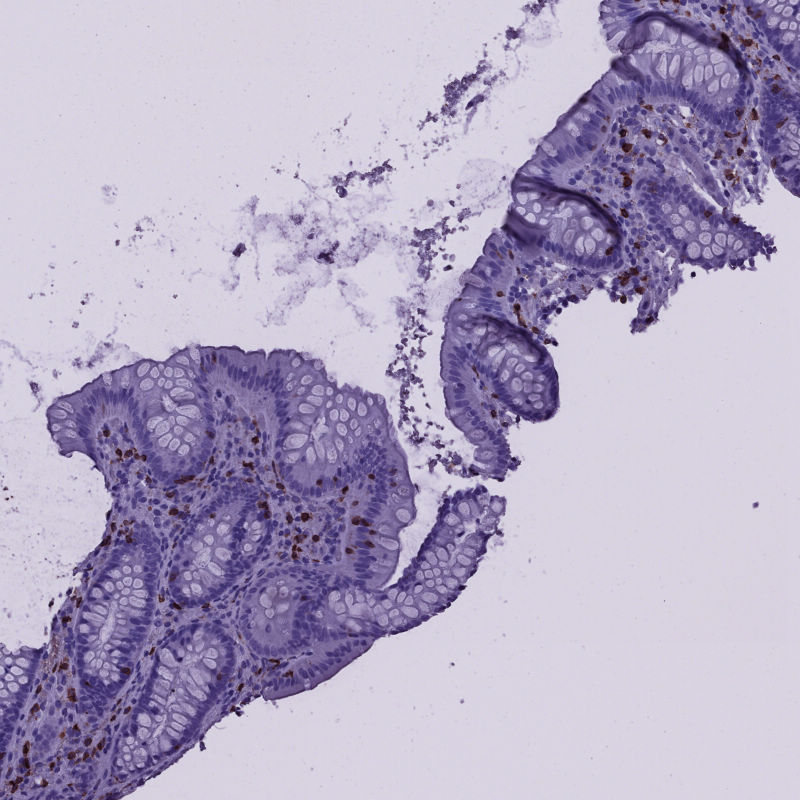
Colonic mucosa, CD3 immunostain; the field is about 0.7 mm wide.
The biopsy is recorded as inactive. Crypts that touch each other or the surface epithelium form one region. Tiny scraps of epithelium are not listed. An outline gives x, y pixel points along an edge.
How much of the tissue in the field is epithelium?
About 55%.
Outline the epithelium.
643,0 603,0 601,33 615,53 608,70 516,171 504,220 460,276 444,315 439,378 445,412 473,448 477,464 469,470 488,479 502,479 512,455 472,379 528,421 545,421 559,407 551,357 508,316 506,294 516,265 541,255 590,270 621,265 617,221 590,196 565,187 565,174 588,160 624,106 673,101 721,129 734,126 746,108 749,71 740,53 694,22 649,10
741,0 773,50 799,70 799,0
773,83 760,94 760,147 780,182 799,198 799,95
638,180 641,208 681,260 708,272 726,266 753,270 760,252 768,259 777,250 772,237 719,211 683,175 665,171
46,411 62,454 96,461 97,430 118,417 154,476 181,485 209,462 214,399 226,390 266,417 277,472 292,491 350,500 338,566 273,568 242,599 238,624 252,651 273,659 306,654 263,682 266,701 314,689 378,639 443,612 476,573 506,510 484,486 448,497 395,579 402,536 417,516 417,489 390,412 376,393 339,385 320,361 293,349 189,345 164,360 143,357 105,372
244,479 222,487 180,538 168,588 183,607 198,608 220,597 256,566 272,541 269,506 258,488
147,528 125,537 78,606 73,625 76,710 92,725 126,687 151,632 161,554
220,624 184,625 158,646 143,690 111,748 108,767 115,778 142,775 171,757 198,731 231,684 236,644
39,646 10,650 0,643 0,783 9,745 41,665
53,721 46,722 35,736 31,754 33,761 42,760 53,749 58,736 58,729